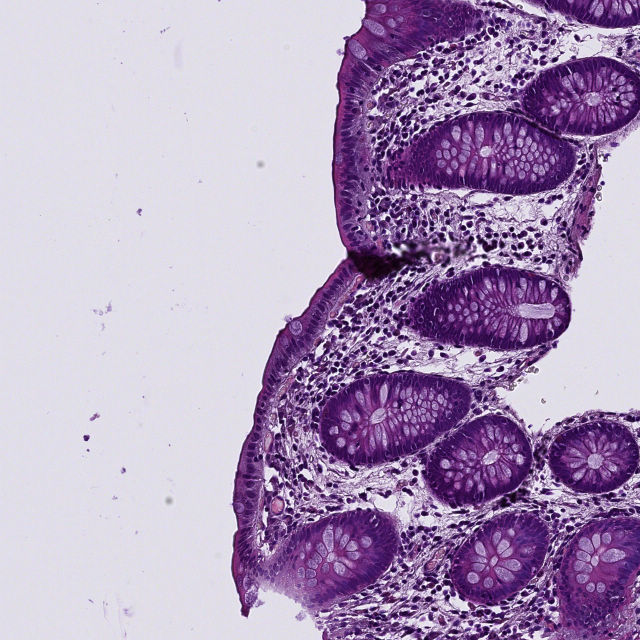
Colonic mucosa, H&E; the field is about 0.6 mm wide.
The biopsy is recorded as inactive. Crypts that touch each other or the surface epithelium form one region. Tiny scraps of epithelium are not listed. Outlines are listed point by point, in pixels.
Epithelium:
(464, 1) (363, 0) (361, 27) (344, 47) (337, 77) (332, 184) (336, 224) (346, 256) (302, 314) (278, 334) (261, 378) (252, 424) (240, 454) (240, 479) (234, 481) (232, 497) (236, 531) (231, 571) (242, 597) (272, 590) (318, 610) (377, 581) (396, 555) (400, 541) (396, 526) (376, 509) (324, 517) (303, 526) (275, 552) (267, 553) (257, 535) (266, 479) (265, 450) (281, 388) (315, 346) (346, 293) (379, 283) (396, 270) (394, 258) (371, 239) (362, 220) (370, 168) (366, 109) (371, 92) (389, 67) (428, 47) (480, 29) (484, 24) (482, 13)
(639, 75) (608, 57) (572, 59) (546, 70) (522, 96) (533, 122) (489, 111) (439, 124) (397, 162) (394, 184) (516, 197) (557, 188) (577, 160) (557, 134) (596, 137) (631, 123) (639, 114)
(522, 0) (603, 29) (639, 25) (639, 0)
(470, 390) (456, 379) (433, 373) (372, 374) (353, 382) (326, 405) (320, 437) (342, 462) (368, 468) (426, 447) (462, 419) (472, 400)
(573, 307) (564, 288) (547, 276) (494, 265) (437, 282) (414, 301) (407, 324) (434, 342) (513, 352) (558, 338)
(515, 422) (489, 414) (444, 441) (424, 472) (434, 497) (452, 508) (473, 507) (516, 488) (529, 475) (533, 451)
(622, 424) (591, 422) (561, 434) (549, 454) (554, 475) (582, 494) (606, 493) (627, 482) (639, 464) (639, 447)
(541, 520) (528, 513) (504, 513) (480, 527) (451, 561) (452, 581) (461, 595) (491, 605) (522, 589) (547, 553) (550, 534)
(639, 519) (593, 520) (573, 537) (557, 578) (559, 639) (609, 638) (639, 575)
Epithelium makes up about 50% of the tissue, in 9 regions, 5 cut by the border.